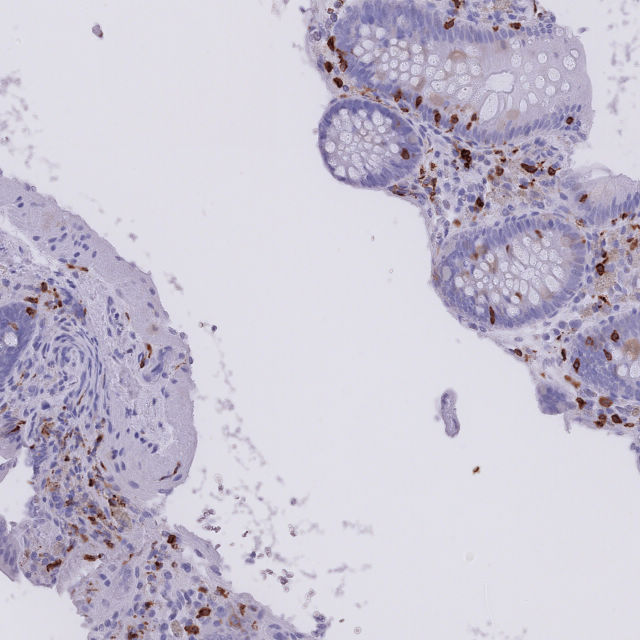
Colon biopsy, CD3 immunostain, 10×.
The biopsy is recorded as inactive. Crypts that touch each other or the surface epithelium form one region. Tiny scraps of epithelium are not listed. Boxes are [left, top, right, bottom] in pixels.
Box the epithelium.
[316, 98, 424, 191]
[333, 0, 595, 154]
[431, 167, 639, 332]
[0, 301, 38, 383]
[539, 383, 576, 414]
[569, 306, 639, 402]
[0, 420, 27, 482]
[0, 514, 23, 582]
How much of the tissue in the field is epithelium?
About 35%.